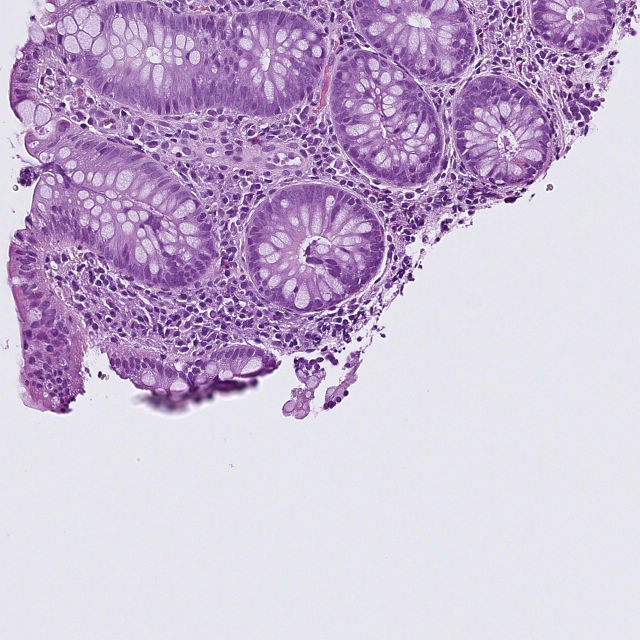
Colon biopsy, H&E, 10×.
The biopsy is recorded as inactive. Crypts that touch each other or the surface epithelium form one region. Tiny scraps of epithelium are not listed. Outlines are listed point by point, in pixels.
Epithelium:
(311, 21) (278, 9) (232, 19) (175, 14) (139, 0) (45, 0) (51, 11) (29, 14) (9, 102) (30, 127) (24, 143) (38, 179) (7, 272) (25, 350) (21, 382) (33, 407) (62, 413) (83, 383) (82, 329) (47, 282) (46, 251) (83, 246) (162, 289) (198, 281) (218, 255) (210, 217) (174, 175) (41, 101) (44, 62) (60, 59) (101, 97) (151, 114) (228, 109) (267, 119) (308, 99) (330, 67) (326, 38)
(355, 0) (360, 30) (379, 53) (361, 50) (337, 66) (330, 89) (337, 135) (364, 171) (414, 187) (434, 173) (444, 147) (437, 115) (414, 78) (442, 84) (462, 74) (474, 53) (474, 30) (460, 0)
(475, 79) (454, 105) (454, 141) (461, 159) (474, 175) (506, 187) (532, 183) (552, 154) (554, 130) (531, 93) (499, 76)
(531, 0) (534, 26) (546, 42) (562, 51) (583, 54) (597, 50) (613, 33) (618, 0)
(327, 184) (284, 188) (258, 207) (246, 232) (247, 267) (258, 289) (298, 314) (329, 309) (361, 290) (385, 254) (374, 213)
(277, 368) (271, 354) (252, 345) (222, 347) (181, 368) (154, 353) (116, 346) (106, 352) (109, 367) (120, 378) (145, 390) (151, 403) (172, 411) (197, 396) (246, 389)
(321, 357) (296, 357) (293, 360) (294, 373) (304, 386) (291, 390) (290, 399) (281, 409) (283, 415) (308, 415) (311, 411) (310, 402) (315, 397) (315, 390) (326, 377) (326, 371) (320, 365) (323, 361)
(360, 351) (358, 350) (353, 352) (347, 359) (344, 367) (348, 370) (348, 373) (344, 380) (337, 386) (332, 386) (327, 389) (322, 407) (324, 410) (330, 410) (340, 403) (349, 393) (348, 388) (357, 380) (356, 372) (361, 363)
Epithelium makes up about 60% of the tissue, in 8 regions, 3 cut by the border.